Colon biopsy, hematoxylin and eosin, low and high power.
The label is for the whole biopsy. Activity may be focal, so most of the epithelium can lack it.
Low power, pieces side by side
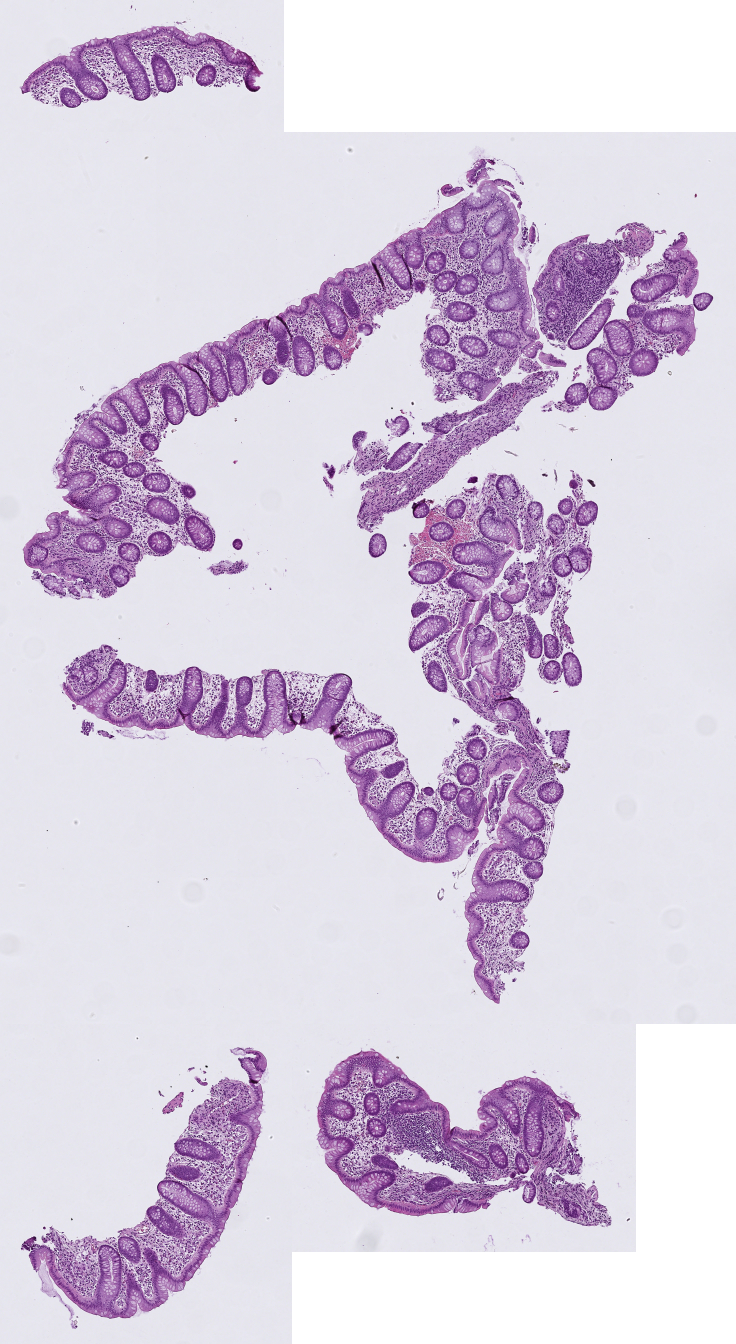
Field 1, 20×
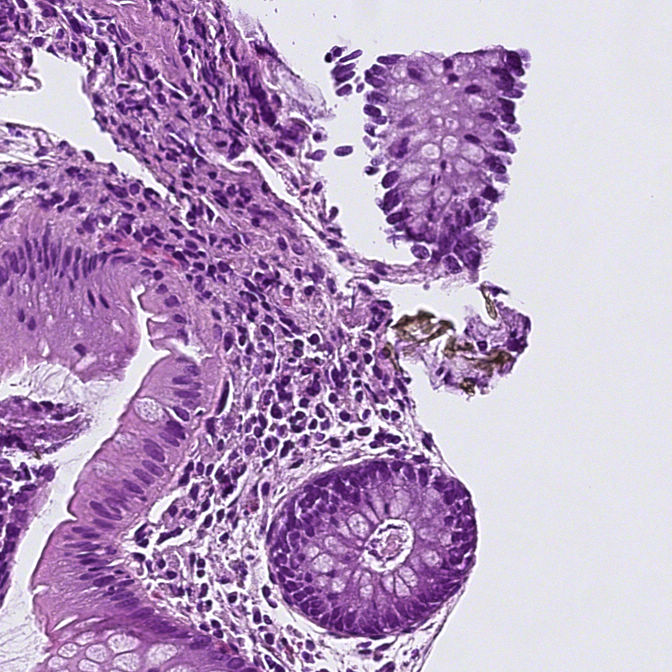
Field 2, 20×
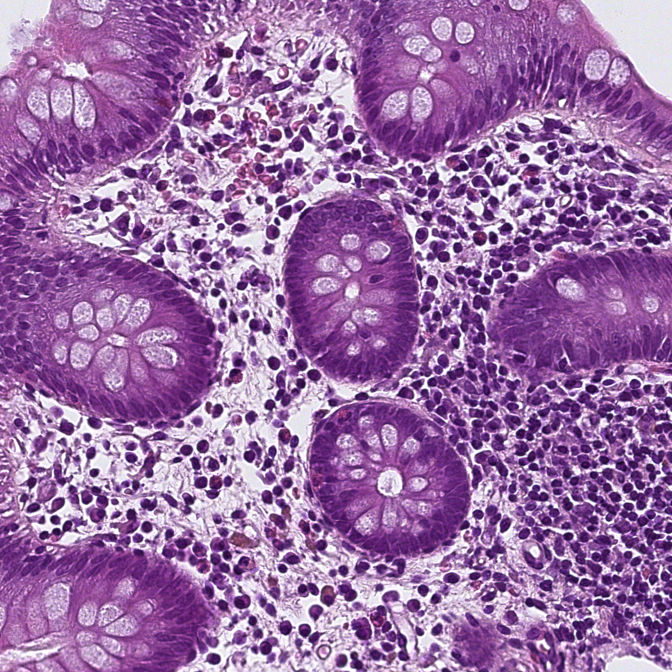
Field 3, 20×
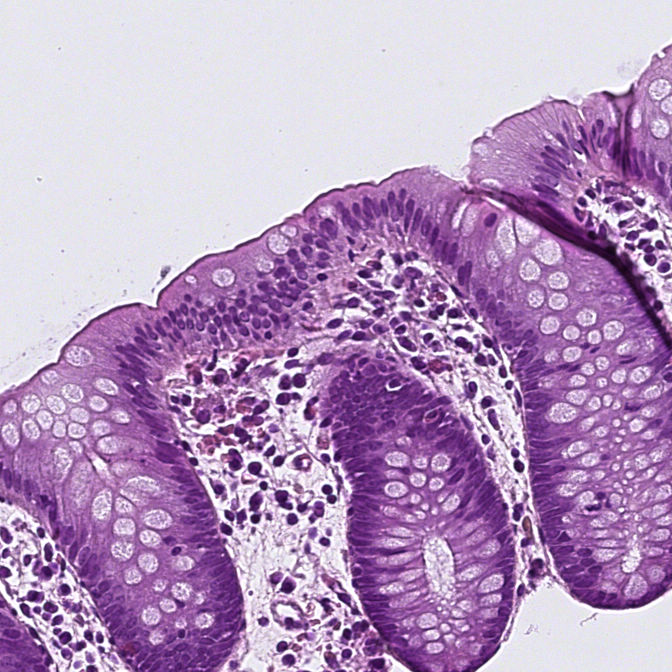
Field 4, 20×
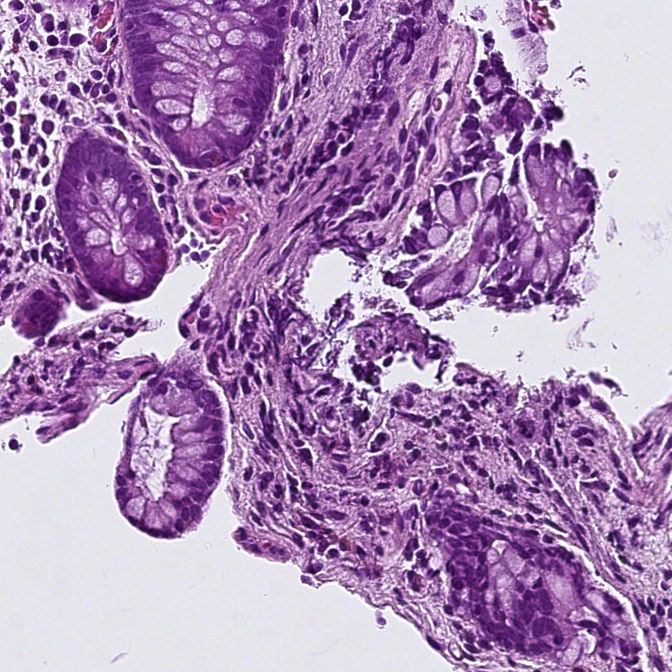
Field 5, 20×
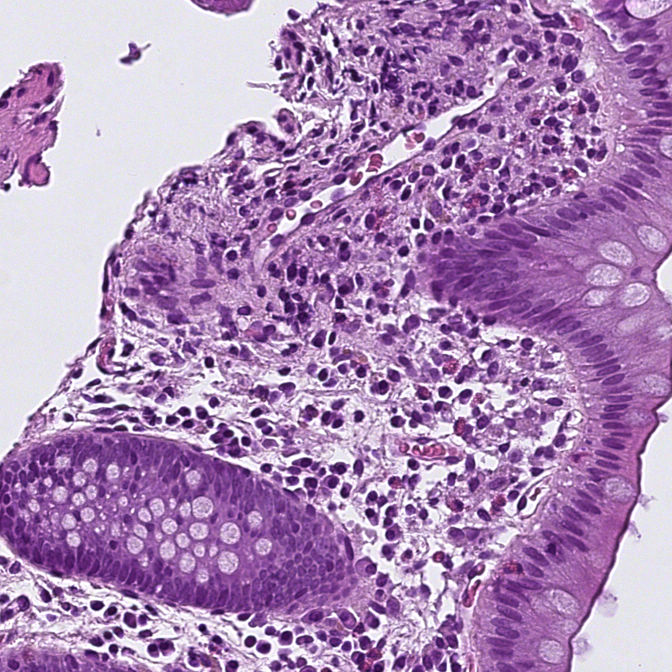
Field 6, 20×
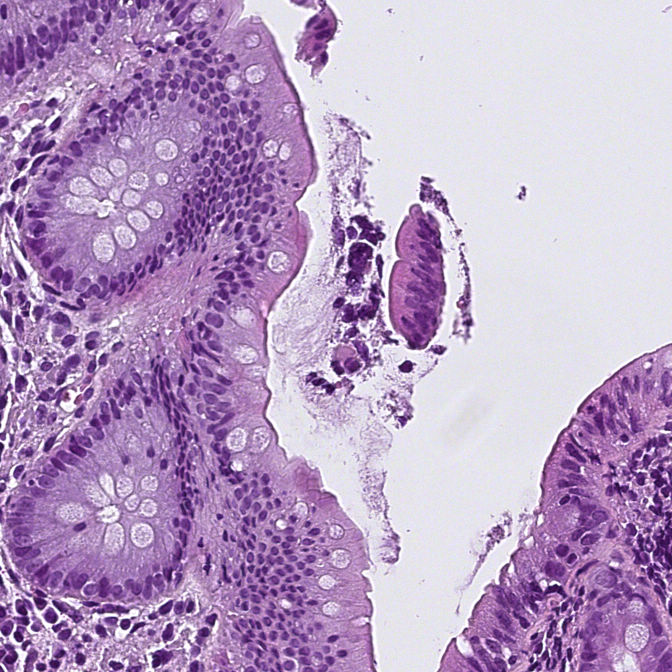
Inactive: the epithelium is free of neutrophils.